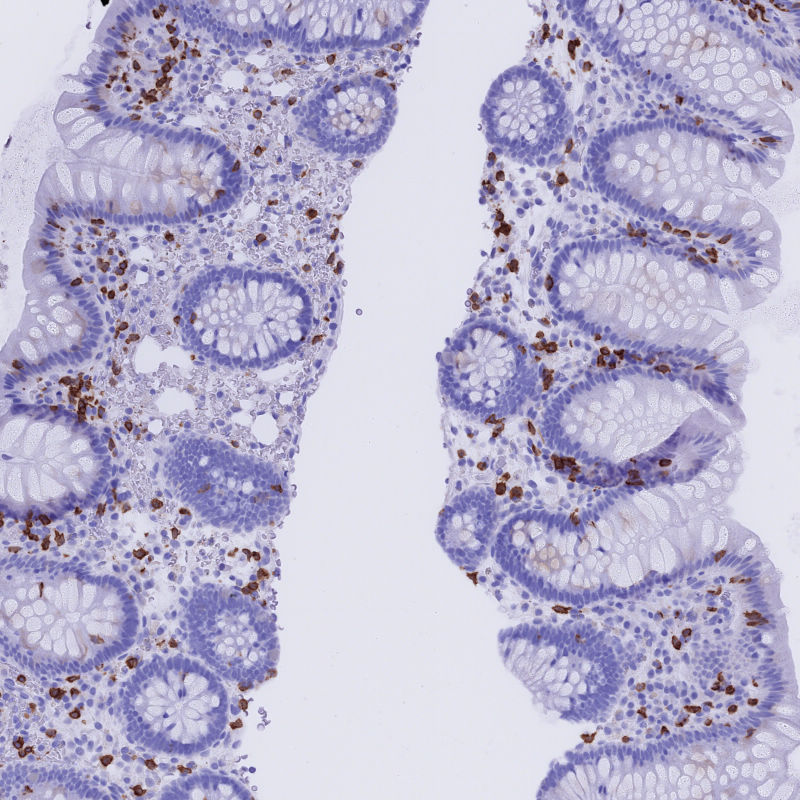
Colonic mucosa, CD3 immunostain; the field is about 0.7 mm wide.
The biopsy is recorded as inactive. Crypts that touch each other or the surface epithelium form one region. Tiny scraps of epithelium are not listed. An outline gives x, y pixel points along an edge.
Epithelium:
(431, 0) (111, 0) (90, 52) (66, 76) (75, 87) (52, 112) (61, 147) (34, 194) (24, 308) (0, 350) (0, 524) (48, 526) (87, 512) (113, 473) (107, 439) (83, 413) (27, 396) (39, 380) (90, 363) (106, 333) (96, 292) (69, 261) (69, 230) (177, 228) (231, 211) (248, 188) (245, 165) (222, 138) (117, 106) (113, 86) (141, 32) (170, 21) (248, 53) (380, 50) (414, 33)
(390, 83) (360, 74) (328, 85) (295, 111) (297, 132) (340, 160) (377, 152) (397, 115) (398, 99)
(566, 0) (602, 57) (698, 114) (621, 122) (595, 136) (586, 151) (594, 187) (626, 212) (714, 241) (734, 258) (711, 261) (643, 235) (566, 244) (545, 279) (550, 306) (630, 364) (586, 370) (545, 407) (537, 429) (549, 449) (613, 488) (582, 510) (529, 509) (501, 525) (496, 492) (472, 487) (439, 512) (434, 537) (459, 570) (475, 571) (491, 554) (548, 604) (645, 601) (708, 572) (728, 578) (739, 604) (736, 626) (708, 632) (688, 669) (703, 689) (746, 676) (757, 694) (745, 709) (655, 741) (570, 751) (535, 799) (799, 799) (789, 759) (799, 746) (799, 691) (782, 577) (727, 503) (741, 474) (735, 439) (747, 423) (741, 389) (751, 362) (738, 321) (767, 300) (782, 273) (781, 230) (754, 190) (783, 176) (794, 144) (785, 107) (799, 99) (799, 0) (756, 0) (787, 19) (794, 42) (787, 50) (715, 0); excluding (701, 117) (703, 115) (710, 118) (720, 119) (722, 121) (736, 127) (749, 137) (750, 142) (747, 144) (739, 144) (734, 135) (731, 133) (728, 133) (724, 130) (712, 126) (704, 121)
(509, 68) (494, 81) (484, 101) (485, 136) (514, 162) (551, 167) (573, 123) (565, 92) (537, 66)
(192, 278) (174, 306) (175, 322) (191, 348) (221, 369) (274, 367) (311, 332) (313, 301) (289, 275) (226, 265)
(480, 320) (460, 331) (440, 355) (438, 387) (443, 404) (467, 421) (499, 425) (538, 406) (541, 386) (523, 336)
(169, 448) (164, 463) (168, 485) (217, 529) (234, 534) (274, 526) (289, 508) (291, 487) (276, 465) (206, 436) (182, 436)
(0, 548) (0, 656) (35, 678) (77, 678) (133, 648) (141, 611) (121, 577)
(209, 584) (189, 598) (185, 610) (189, 644) (224, 679) (243, 690) (254, 690) (277, 670) (280, 641) (276, 623) (258, 603) (233, 589)
(502, 632) (502, 660) (562, 720) (598, 722) (615, 706) (631, 667) (619, 640) (592, 623) (526, 623)
(0, 769) (0, 799) (113, 799) (79, 772) (56, 764)
(157, 657) (125, 685) (116, 719) (129, 741) (154, 752) (181, 756) (202, 753) (226, 733) (228, 692) (209, 670) (182, 656)
(159, 798) (255, 799) (240, 782) (226, 775) (202, 773) (187, 779) (179, 779) (165, 788)
Epithelium makes up about 60% of the tissue, in 13 regions, 5 cut by the border.